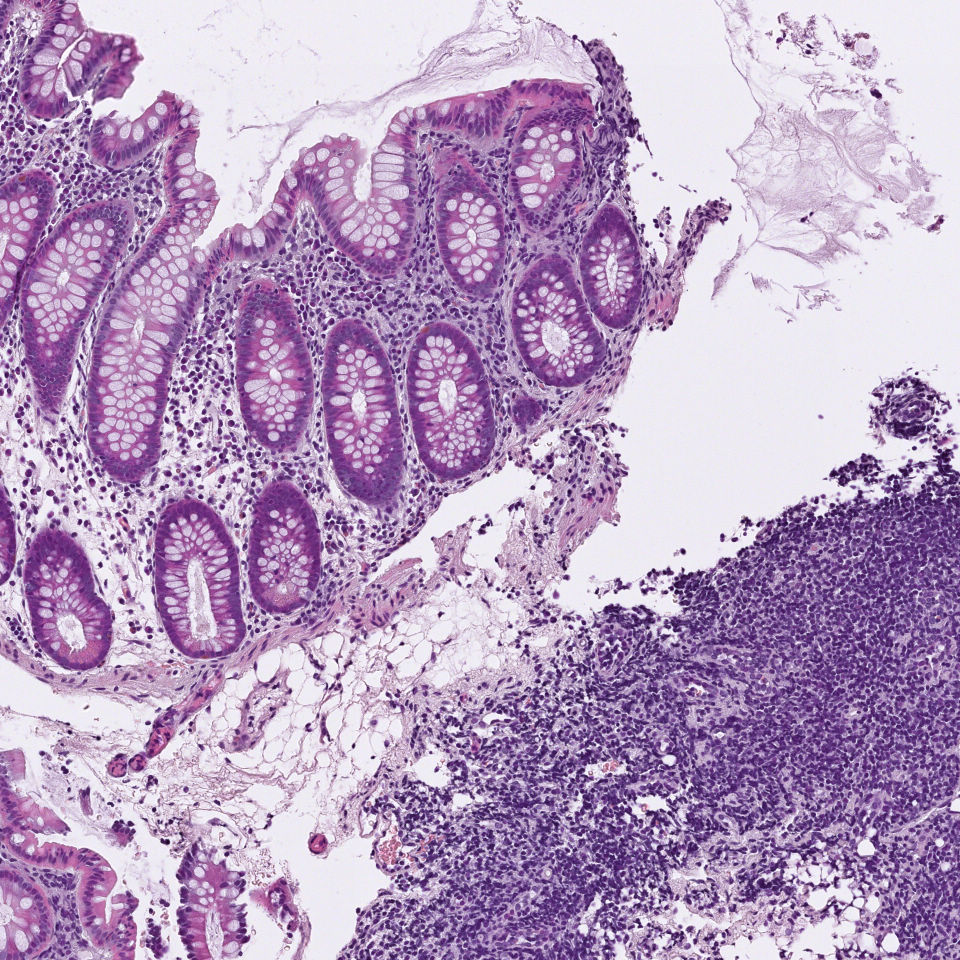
Colonic mucosa, H&E; the field is about 0.9 mm wide.
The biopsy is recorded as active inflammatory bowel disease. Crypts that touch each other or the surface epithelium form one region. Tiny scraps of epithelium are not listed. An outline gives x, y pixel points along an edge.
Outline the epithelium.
0,0 0,49 19,10 36,10 43,16 42,29 21,72 21,98 30,113 44,118 68,114 75,102 68,95 82,95 103,65 109,71 99,84 96,100 123,97 140,61 131,38 88,27 77,0
589,86 521,79 405,107 371,156 365,200 356,197 354,185 365,151 348,137 325,138 304,150 252,227 227,228 205,249 193,243 208,227 219,196 213,179 195,166 197,111 167,92 133,120 116,117 116,110 93,123 90,149 104,166 126,165 172,139 164,168 167,212 109,297 92,348 88,440 104,468 130,482 157,462 174,359 204,292 227,263 273,254 301,203 313,207 334,244 365,271 386,277 404,265 418,218 416,142 423,130 489,143 500,137 510,112 525,105 509,189 525,227 541,233 554,226 584,172 581,128 595,115
32,170 0,189 0,330 18,304 34,398 52,422 80,334 135,222 126,202 98,202 73,212 39,245 56,194 52,180
444,153 437,164 441,179 436,204 439,250 459,289 483,298 497,286 506,262 508,230 504,211 467,164 453,153
553,254 538,262 515,289 510,321 521,356 538,379 550,386 572,388 599,370 606,348 572,266; excluding 546,322 551,322 568,333 569,345 562,349 559,355 551,353 544,344 543,331
607,206 583,240 579,267 592,310 604,324 620,330 635,317 646,282 635,234 623,213
259,279 247,288 237,321 236,384 248,430 281,453 297,447 308,425 314,372 290,297
348,320 331,332 322,401 329,454 345,491 384,508 396,504 405,473 396,382 376,336
437,323 419,334 410,351 408,406 421,460 441,479 452,481 485,466 497,428 489,382 475,347 455,327; excluding 443,380 451,380 456,389 454,406 450,410 446,410 439,400 440,384
0,484 0,587 10,578 18,551 15,516
182,500 165,511 155,534 157,613 180,652 195,660 223,659 239,649 247,632 239,552 211,508; excluding 192,561 199,563 206,582 210,609 213,615 216,630 214,636 210,636 205,627 202,625 198,625 195,632 192,631 190,619 191,611 189,609 189,600 192,589 188,579 188,570
274,482 254,511 249,584 263,609 287,615 307,605 323,572 323,545 312,507 289,483
518,394 511,401 509,421 517,431 526,433 532,430 540,421 543,415 543,406 534,397
45,530 35,538 24,571 34,637 62,668 86,672 105,662 114,617 96,590 83,549 65,533; excluding 60,617 73,615 80,622 86,642 82,648 73,648 60,633 57,623
0,750 1,833 8,848 31,864 76,871 80,875 83,925 93,943 108,954 108,959 135,959 137,924 133,913 139,904 137,898 129,891 111,894 117,874 109,862 92,849 54,841 39,843 38,834 65,835 69,827 52,810 21,793 17,783 26,775 23,752
0,866 0,905 7,905 14,917 3,926 6,938 0,948 0,959 28,959 50,939 53,915 44,894 29,877
195,844 184,855 176,875 180,884 176,922 189,959 215,959 208,929 217,921 223,937 222,957 240,956 250,936 246,905 235,902 245,891 246,882 239,873 218,861 213,850
249,893 250,899 270,917 279,917 283,920 291,917 292,919 287,925 289,931 298,927 298,909 292,902 290,887 283,876
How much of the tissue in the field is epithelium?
About 25%.